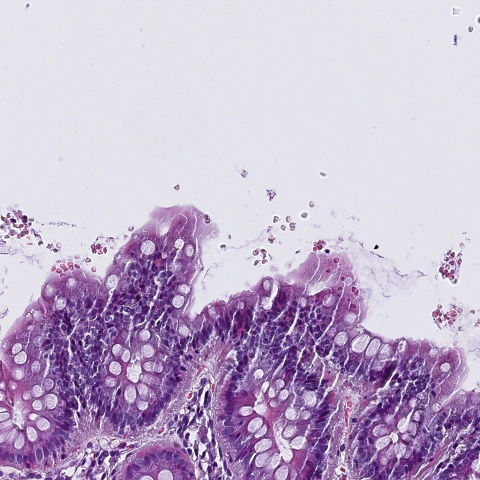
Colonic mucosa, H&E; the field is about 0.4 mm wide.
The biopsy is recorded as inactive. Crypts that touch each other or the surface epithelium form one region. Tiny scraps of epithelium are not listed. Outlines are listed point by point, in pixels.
Epithelium:
(4, 341) (6, 467) (46, 469) (93, 435) (144, 436) (208, 367) (218, 441) (241, 479) (320, 479) (339, 402) (333, 384) (368, 396) (391, 378) (399, 388) (357, 426) (357, 478) (412, 479) (445, 438) (466, 432) (465, 449) (436, 479) (479, 479) (479, 392) (456, 392) (455, 351) (366, 329) (340, 254) (314, 255) (192, 315) (200, 224) (179, 206) (158, 210) (103, 276) (50, 279)
(194, 467) (181, 450) (161, 444) (140, 451) (123, 469) (120, 479) (195, 479)
Epithelium makes up about 75% of the tissue, in 2 regions, 2 cut by the border.